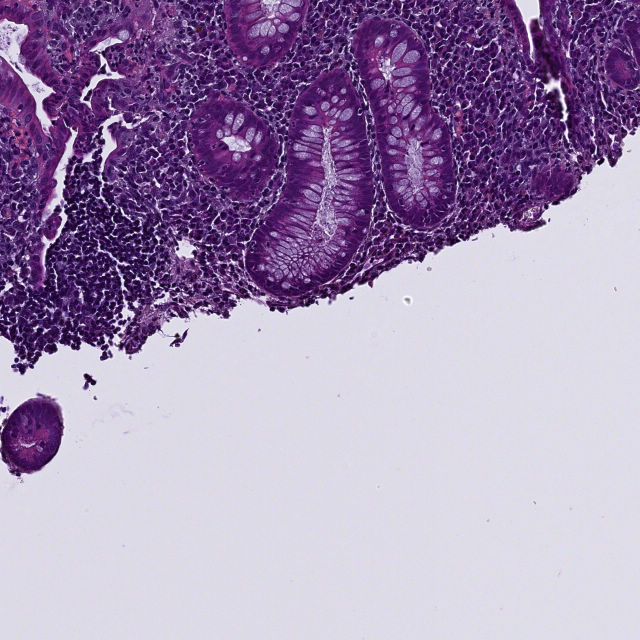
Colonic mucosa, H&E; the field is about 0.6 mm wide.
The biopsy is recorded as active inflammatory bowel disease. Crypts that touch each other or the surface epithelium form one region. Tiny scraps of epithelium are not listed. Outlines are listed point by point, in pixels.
Epithelium:
157,0 138,0 123,11 115,23 99,29 90,37 84,51 84,66 69,86 60,80 47,51 46,20 32,0 0,0 0,22 14,23 26,30 20,46 22,63 32,75 53,90 43,101 50,122 46,126 38,115 38,106 27,85 0,55 0,104 28,134 38,154 38,219 54,193 57,170 69,141 74,140 74,154 80,156 92,145 93,136 99,132 100,125 143,95 143,86 133,79 103,79 91,91 90,103 81,101 83,90 90,85 102,63 97,47 110,40 125,43 134,40 138,32 149,28 155,19
119,121 112,122 109,125 110,133 116,142 114,149 103,166 103,175 107,180 116,178 122,158 129,149 133,139 132,130
211,101 190,123 194,156 202,172 231,196 242,200 255,197 273,173 276,138 246,106
233,48 257,66 280,59 302,28 310,0 227,0
340,70 299,99 286,145 286,185 246,254 254,282 278,297 303,295 341,273 372,215 367,128 357,92
374,19 357,32 354,47 375,118 387,200 408,225 432,228 456,198 452,135 431,105 425,48 406,26
500,0 511,15 518,44 522,48 522,57 529,71 536,73 544,81 549,75 559,79 565,73 560,38 553,25 555,0 538,0 542,21 535,19 530,32 527,31 516,2
639,12 624,27 633,54 631,56 615,47 605,62 612,82 629,90 639,85
41,241 32,246 27,261 31,269 31,279 36,283 40,282 43,277 43,250 45,245
534,181 533,189 549,200 566,198 571,194 575,184 575,179 570,172 561,167 545,169
45,400 24,403 5,423 1,434 3,453 13,466 24,472 44,467 62,441 64,423 59,408
Epithelium makes up about 35% of the tissue, in 11 regions, 5 cut by the border.